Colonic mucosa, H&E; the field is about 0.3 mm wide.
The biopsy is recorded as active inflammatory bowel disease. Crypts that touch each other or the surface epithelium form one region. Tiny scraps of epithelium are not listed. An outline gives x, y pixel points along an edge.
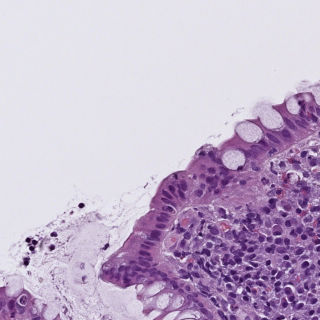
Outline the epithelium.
(318, 96) (312, 91) (290, 95) (272, 108) (279, 120) (276, 125) (261, 117) (243, 121) (231, 138) (203, 149) (186, 169) (168, 176) (124, 244) (101, 265) (101, 278) (133, 289) (143, 312) (152, 319) (217, 319) (208, 302) (165, 261) (169, 229) (186, 207) (230, 204) (249, 197) (266, 160) (319, 130)
(0, 288) (0, 319) (62, 319) (59, 316) (49, 317) (47, 306) (40, 304) (26, 290) (12, 291) (7, 286)
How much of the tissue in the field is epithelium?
About 35%.